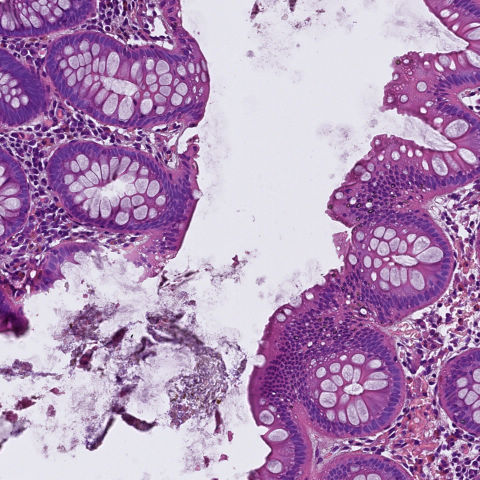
Colonic mucosa, H&E; the field is about 0.4 mm wide.
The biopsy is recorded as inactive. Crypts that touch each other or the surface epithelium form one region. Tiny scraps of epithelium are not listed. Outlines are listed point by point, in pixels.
Epithelium makes up about 55% of the tissue, in 9 regions, 7 cut by the border.
Epithelium:
0,48 0,125 30,123 48,108 50,90 34,71
0,36 28,39 62,31 84,22 93,13 95,0 2,0
48,49 45,67 56,93 104,125 191,128 203,119 210,74 197,41 183,26 179,0 143,1 159,12 170,48 128,46 104,33 83,31 59,38
479,0 424,0 465,46 404,56 384,89 387,107 449,146 378,136 328,204 350,230 342,266 269,318 247,393 269,451 248,479 413,479 388,458 355,452 314,475 310,432 371,437 403,405 405,374 386,329 438,300 455,267 426,204 479,177 479,117 461,100 479,86
1,147 0,244 21,229 27,220 31,205 31,188 20,163
100,248 92,242 70,242 53,248 35,269 35,273 26,278 31,292 36,294 53,288 58,281 66,281 67,269 84,265 88,260 99,265
61,146 47,168 52,190 71,216 87,227 143,236 144,242 126,257 143,269 144,279 153,278 180,250 196,209 196,147 190,144 177,166 168,169 148,154 92,141
0,281 0,335 20,337 26,332 28,322 23,311 13,302
454,357 444,366 438,378 437,395 445,413 454,423 479,436 479,348